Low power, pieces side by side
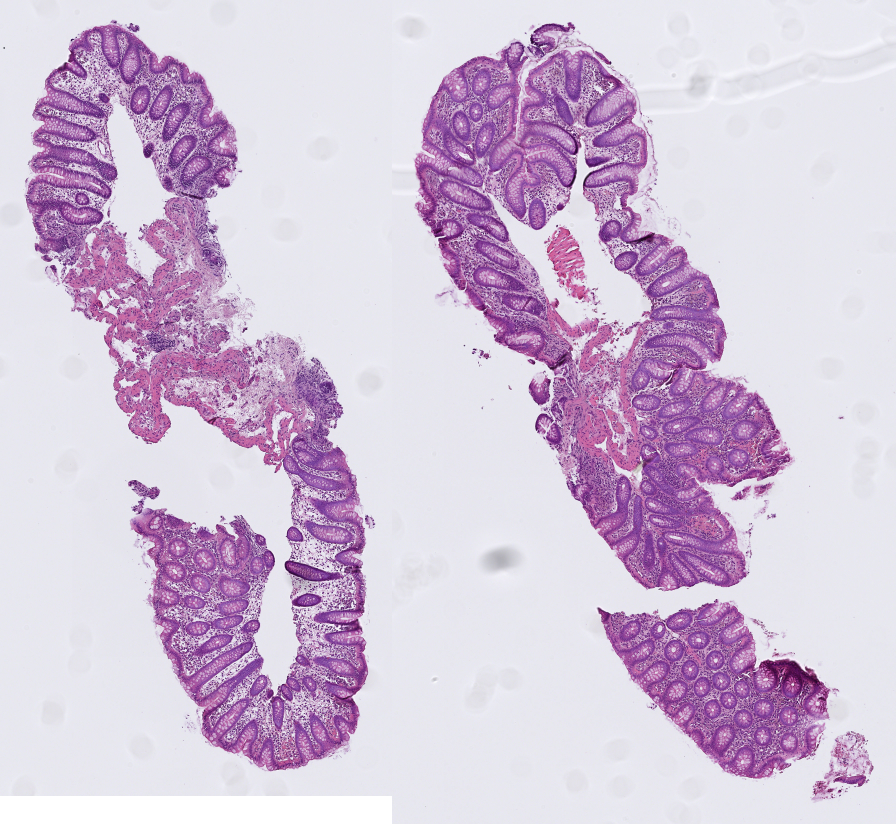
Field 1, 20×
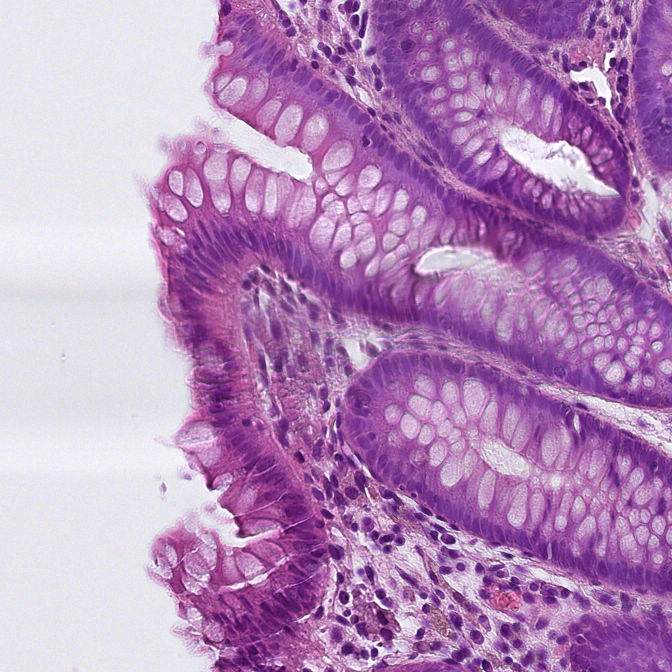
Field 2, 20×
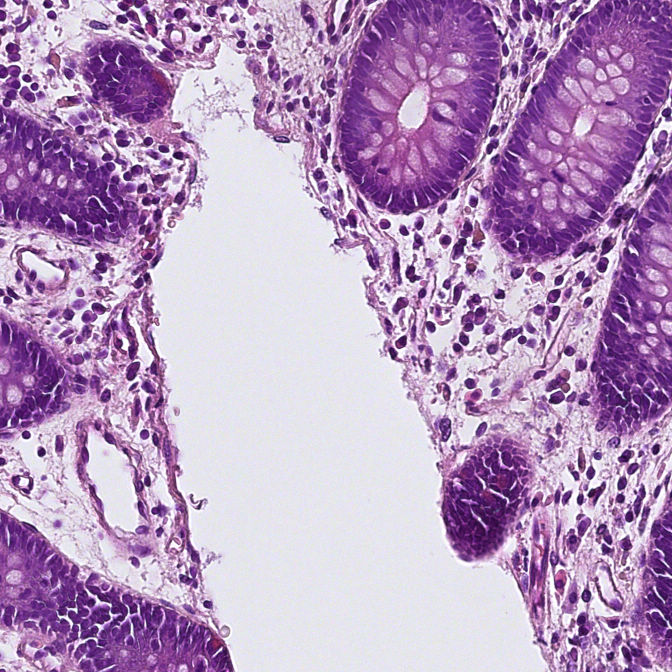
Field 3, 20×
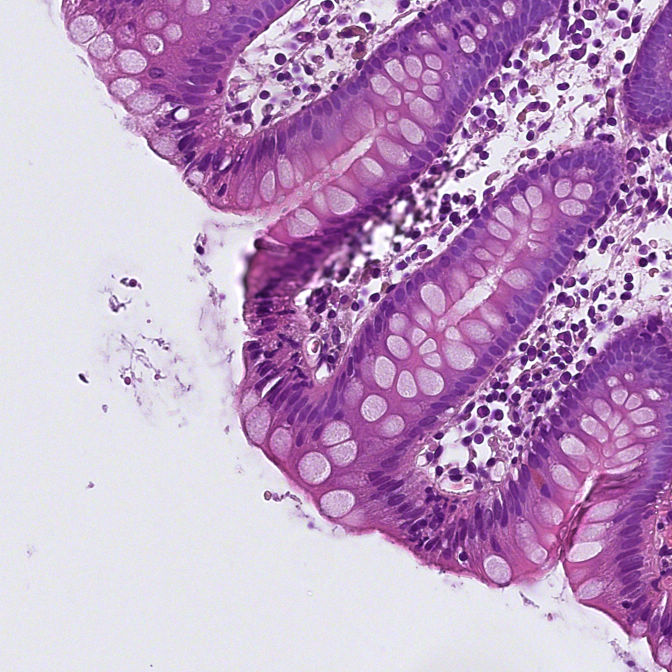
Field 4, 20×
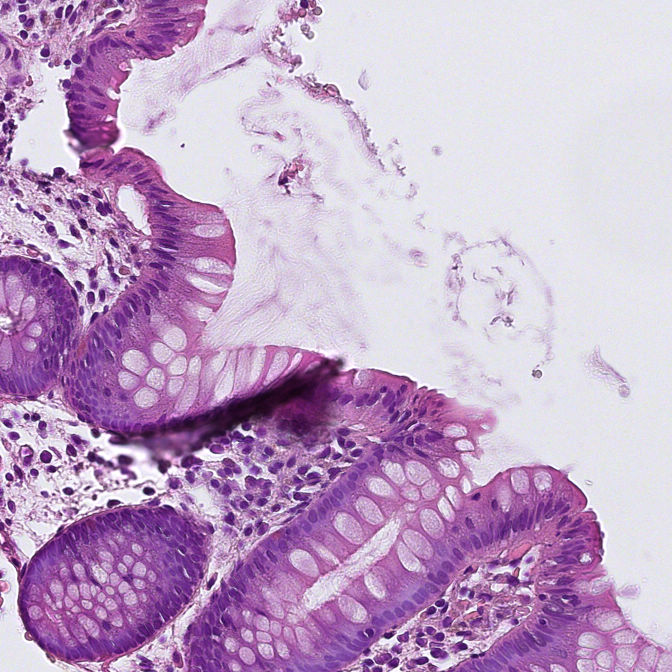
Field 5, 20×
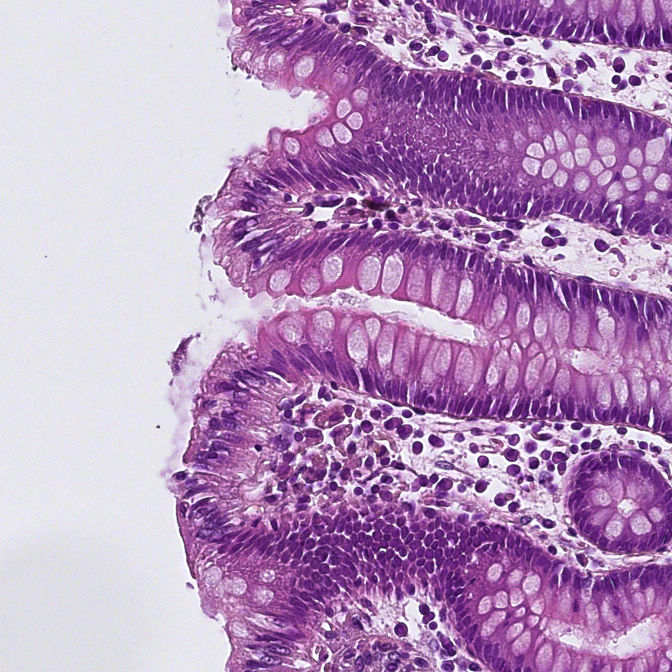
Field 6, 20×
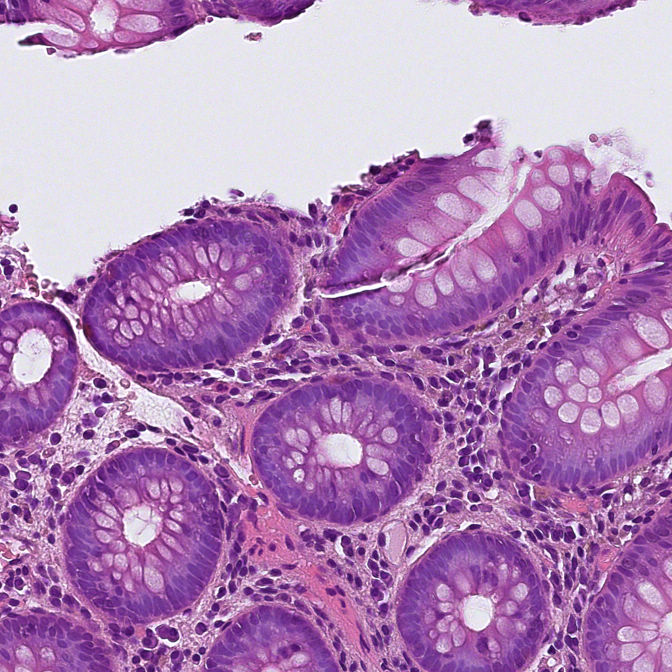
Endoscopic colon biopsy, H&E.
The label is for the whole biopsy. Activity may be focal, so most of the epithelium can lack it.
Inactive: the epithelium is free of neutrophils.